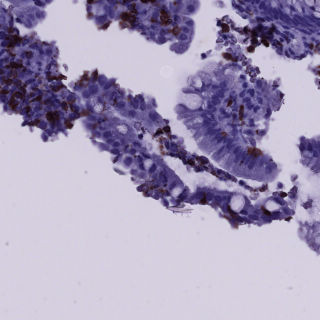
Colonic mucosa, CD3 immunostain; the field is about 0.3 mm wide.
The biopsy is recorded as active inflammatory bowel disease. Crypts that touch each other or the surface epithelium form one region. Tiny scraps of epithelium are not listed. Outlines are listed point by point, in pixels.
Epithelium makes up about 40% of the tissue, in 7 regions, 5 cut by the border.
Epithelium:
0,29 15,34 23,27 32,28 43,18 46,6 53,0 0,0
74,84 74,90 85,100 87,129 162,198 173,204 207,205 232,225 269,225 292,214 286,196 280,192 260,197 206,185 190,188 160,158 143,149 126,121 133,119 151,130 163,126 166,117 157,111 154,99 147,101 141,94 127,93 115,79 94,72 85,72
199,0 169,0 174,11 170,51 176,56 185,54 191,47 195,34 193,16 199,10
207,64 180,91 175,107 178,118 198,148 222,167 247,180 274,181 278,168 271,158 228,131 218,116 235,80 232,66 224,62
236,0 295,29 319,29 319,0
303,135 299,138 297,145 302,157 300,161 319,176 319,137 306,138
303,223 301,225 301,231 306,243 314,251 319,253 319,223